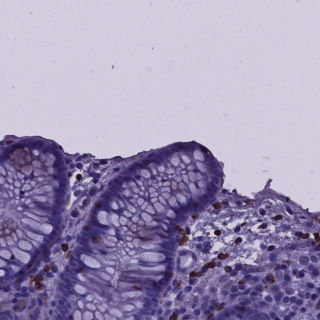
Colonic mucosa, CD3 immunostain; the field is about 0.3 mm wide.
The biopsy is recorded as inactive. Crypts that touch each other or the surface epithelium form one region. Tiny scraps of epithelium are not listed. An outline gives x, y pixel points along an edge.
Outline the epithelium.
40,137 0,146 0,290 25,279 62,231 66,158 57,144
208,148 174,143 109,182 55,284 51,319 151,317 173,274 184,226 219,190 222,166
266,317 254,306 241,302 228,307 214,319 266,319
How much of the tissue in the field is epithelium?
About 50%.